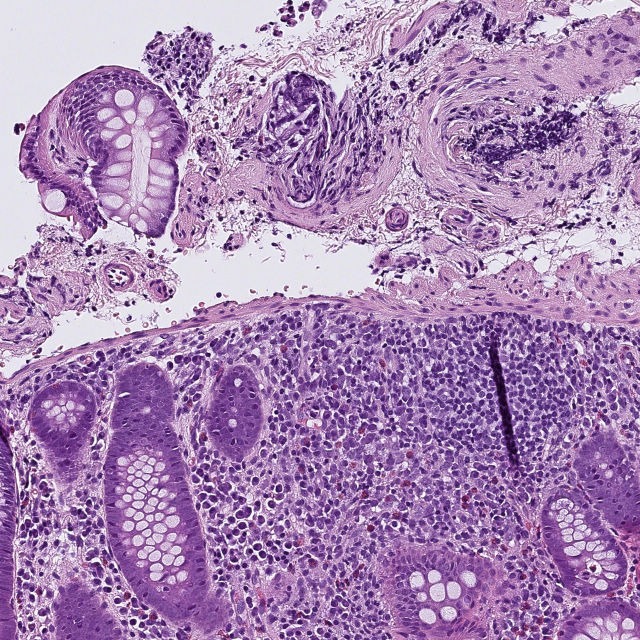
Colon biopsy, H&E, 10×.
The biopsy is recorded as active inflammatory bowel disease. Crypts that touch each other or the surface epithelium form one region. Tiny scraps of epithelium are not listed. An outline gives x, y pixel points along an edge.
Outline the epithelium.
100,67 30,121 21,169 41,196 62,195 58,215 85,237 106,215 159,238 177,203 188,125 175,100 137,71; excluding 142,121 142,127 148,134 150,139 149,162 147,165 146,188 142,193 142,197 140,199 134,200 132,198 131,192 133,188 133,171 135,166 135,130 138,126 138,123; excluding 51,118 55,119 58,130 93,161 89,188 83,183 64,176 53,167 47,144 47,129
75,382 61,382 45,388 36,395 28,410 30,427 41,443 57,483 65,488 78,479 83,469 86,445 98,409 92,393
139,363 116,382 104,465 108,541 141,600 174,623 209,633 229,611 211,588 207,546 174,429 175,395 161,368
244,366 227,372 214,389 208,407 206,429 211,441 226,459 233,461 252,450 264,422 259,382
0,400 0,639 16,639 17,618 12,605 16,567 14,537 19,500 14,457
610,433 585,442 574,462 596,507 578,490 561,488 540,514 544,541 564,586 594,600 567,620 559,639 639,639 639,610 606,599 623,586 629,566 598,512 620,531 639,534 639,469
59,589 54,608 54,639 125,639 113,616 86,584 74,579
380,560 394,639 490,639 477,614 479,597 497,573 490,561 429,547 393,549
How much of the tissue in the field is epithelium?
About 20%.